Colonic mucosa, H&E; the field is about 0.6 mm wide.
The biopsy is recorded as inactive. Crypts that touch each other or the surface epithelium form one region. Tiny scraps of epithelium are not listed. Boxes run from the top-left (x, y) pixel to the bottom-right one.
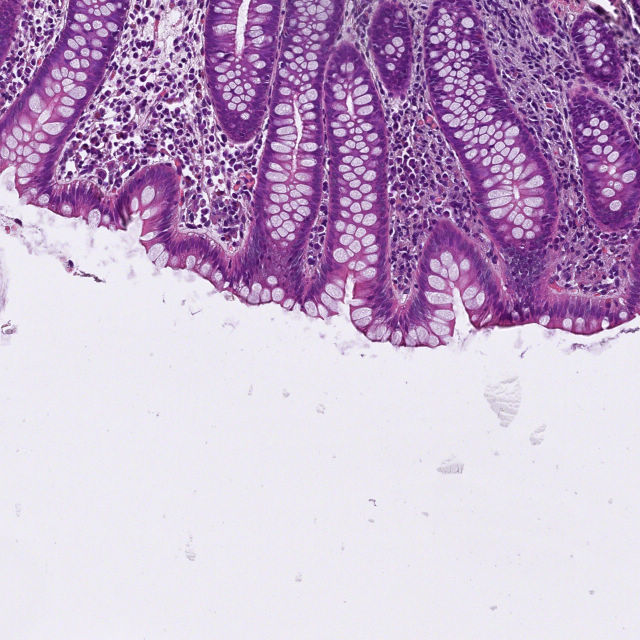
Epithelium makes up about 60% of the tissue, in 6 regions, 4 cut by the border.
Epithelium:
(0, 0) to (639, 349)
(0, 0) to (24, 71)
(369, 1) to (414, 95)
(530, 3) to (556, 39)
(570, 89) to (639, 230)
(570, 12) to (623, 88)